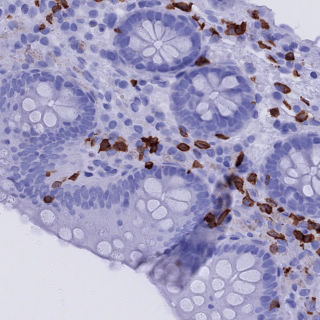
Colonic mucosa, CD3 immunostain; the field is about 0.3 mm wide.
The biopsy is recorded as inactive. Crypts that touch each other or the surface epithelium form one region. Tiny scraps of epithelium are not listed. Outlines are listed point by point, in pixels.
Epithelium:
0,79 1,205 65,245 143,272 177,319 289,319 276,258 258,242 216,236 202,176 153,163 116,180 72,180 72,157 100,119 93,93 49,70
120,23 114,44 127,67 150,75 184,72 172,87 169,108 176,122 193,136 229,138 256,117 256,91 238,66 194,67 203,50 203,37 192,20 164,9 143,9
304,132 275,145 261,168 260,187 289,212 319,218 319,134
Epithelium makes up about 55% of the tissue, in 3 regions, 2 cut by the border.